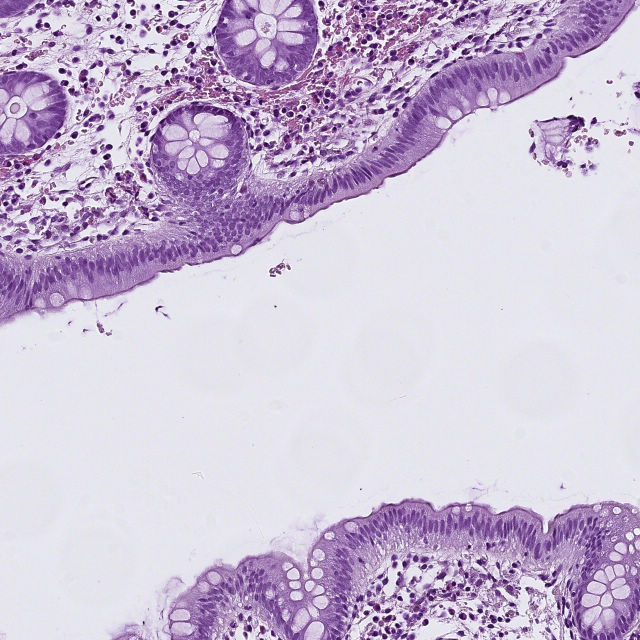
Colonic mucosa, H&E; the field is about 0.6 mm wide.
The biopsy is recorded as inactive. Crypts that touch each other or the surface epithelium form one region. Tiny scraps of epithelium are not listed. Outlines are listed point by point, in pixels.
Epithelium:
(51, 75) (35, 71) (0, 75) (0, 156) (36, 150) (63, 126) (70, 104)
(634, 0) (574, 0) (572, 12) (546, 39) (446, 69) (353, 161) (289, 184) (260, 180) (248, 167) (236, 114) (205, 102) (179, 106) (151, 138) (150, 160) (173, 197) (161, 231) (66, 256) (25, 260) (0, 253) (0, 325) (119, 295) (185, 265) (239, 256) (281, 223) (302, 223) (367, 194) (430, 154) (467, 115) (513, 103) (553, 80) (568, 58) (606, 41)
(0, 20) (15, 17) (37, 0) (0, 0)
(224, 1) (214, 34) (234, 77) (277, 87) (308, 66) (320, 37) (311, 0)
(535, 119) (533, 122) (538, 129) (539, 138) (531, 143) (528, 153) (533, 159) (559, 159) (560, 170) (568, 172) (574, 162) (567, 154) (571, 143) (576, 143) (575, 135) (586, 130) (585, 119) (574, 114) (553, 116) (542, 120)
(639, 513) (617, 502) (578, 503) (545, 521) (527, 509) (496, 512) (473, 502) (384, 504) (329, 527) (305, 565) (267, 552) (206, 570) (174, 602) (168, 639) (214, 639) (238, 606) (263, 614) (287, 639) (343, 639) (356, 578) (389, 548) (463, 550) (492, 542) (545, 566) (572, 552) (575, 631) (581, 639) (623, 639) (639, 619)
Epithelium makes up about 45% of the tissue, in 6 regions, 5 cut by the border.